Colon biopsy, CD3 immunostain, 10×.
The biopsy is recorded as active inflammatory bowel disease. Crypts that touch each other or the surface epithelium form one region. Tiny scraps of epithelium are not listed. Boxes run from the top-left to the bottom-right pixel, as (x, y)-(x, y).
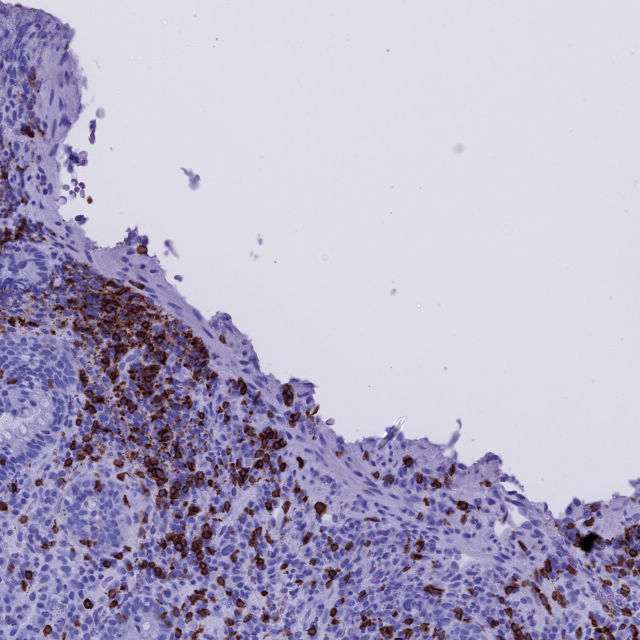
Epithelium:
(0, 332)-(78, 495)
(67, 477)-(143, 550)
(100, 598)-(172, 639)
Epithelium makes up about 10% of the tissue, in 3 regions, 2 cut by the border.